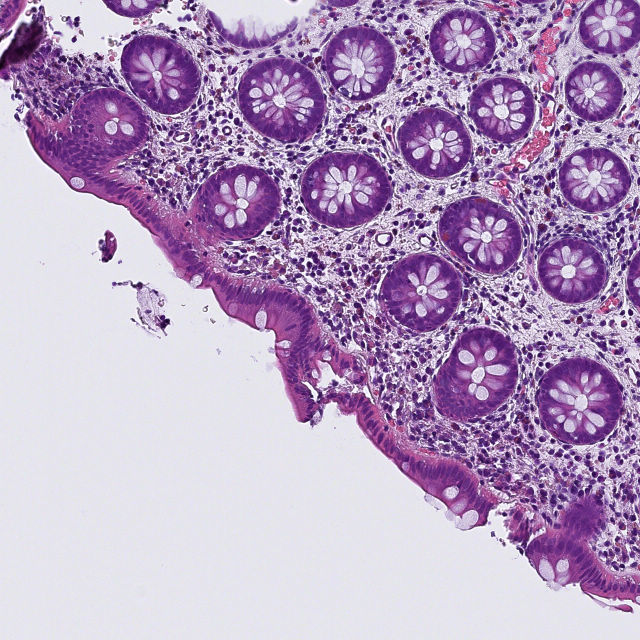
Colon biopsy, H&E, 10×.
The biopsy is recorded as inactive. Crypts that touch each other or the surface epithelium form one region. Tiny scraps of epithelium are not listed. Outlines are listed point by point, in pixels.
Epithelium:
27,0 0,0 0,35 14,23 23,10
26,115 26,133 34,150 70,188 125,208 152,235 180,278 195,289 210,289 232,318 273,332 278,368 299,421 314,424 315,411 322,414 320,405 334,402 342,414 355,416 370,442 468,528 485,525 498,502 474,475 455,462 411,448 364,393 325,394 317,386 319,361 359,388 369,376 358,357 321,329 308,301 287,289 228,274 206,254 205,243 252,237 277,215 281,194 263,170 247,164 221,170 202,186 189,215 180,217 117,170 117,163 141,147 150,131 149,118 134,99 104,88 87,95 67,121 50,123 31,112
102,0 118,15 131,19 143,18 154,12 166,0
134,39 121,57 121,72 132,90 162,114 175,115 187,109 202,81 190,54 166,37 145,35
207,12 207,17 222,38 235,46 248,50 260,50 272,46 283,39 294,28 294,23 291,21 283,27 275,28 271,32 265,27 258,32 254,27 248,29 245,22 241,19 231,28 226,26 215,13 210,10
261,61 241,80 239,108 243,116 270,138 304,140 319,128 327,110 320,84 308,69 291,59
364,26 342,30 326,48 323,60 332,86 354,103 381,94 393,78 397,63 395,49 386,37
425,108 411,115 400,128 398,144 414,170 439,180 459,172 468,163 473,144 464,124 442,109
454,9 433,26 430,50 443,68 465,74 489,63 497,41 484,17 473,10
495,77 474,91 469,102 469,112 484,135 494,141 510,144 528,133 536,115 536,106 531,90 521,81
585,62 575,68 565,81 565,98 575,114 589,122 600,123 617,112 624,90 619,77 609,66
581,14 579,34 585,46 592,51 614,56 630,51 639,42 639,4 635,0 595,0
364,153 329,153 308,168 301,194 316,219 346,229 372,220 391,197 390,181 375,159
418,253 394,266 382,283 379,300 401,324 432,331 458,308 462,285 458,273 444,260
451,204 442,215 438,229 444,243 462,261 479,271 496,275 518,259 523,238 510,212 480,197 468,197
564,238 542,253 538,277 547,293 561,302 576,305 598,295 606,284 608,272 602,256 588,242
588,147 565,160 559,171 559,185 565,198 588,213 602,212 625,198 631,175 613,152 603,147
639,252 629,265 626,278 627,294 639,309
499,332 487,328 467,332 440,369 434,394 439,410 448,418 465,421 484,416 513,393 519,375 516,351
577,357 557,365 545,376 538,405 545,427 555,437 588,446 603,440 615,428 624,409 623,395 610,370 594,360
515,505 504,524 509,530 507,538 521,546 542,578 564,586 578,582 587,593 613,600 631,600 639,605 639,576 608,570 590,549 590,543 601,536 607,523 600,499 591,497 572,505 556,529 544,524 521,504
Epithelium makes up about 45% of the tissue, in 21 regions, 5 cut by the border.